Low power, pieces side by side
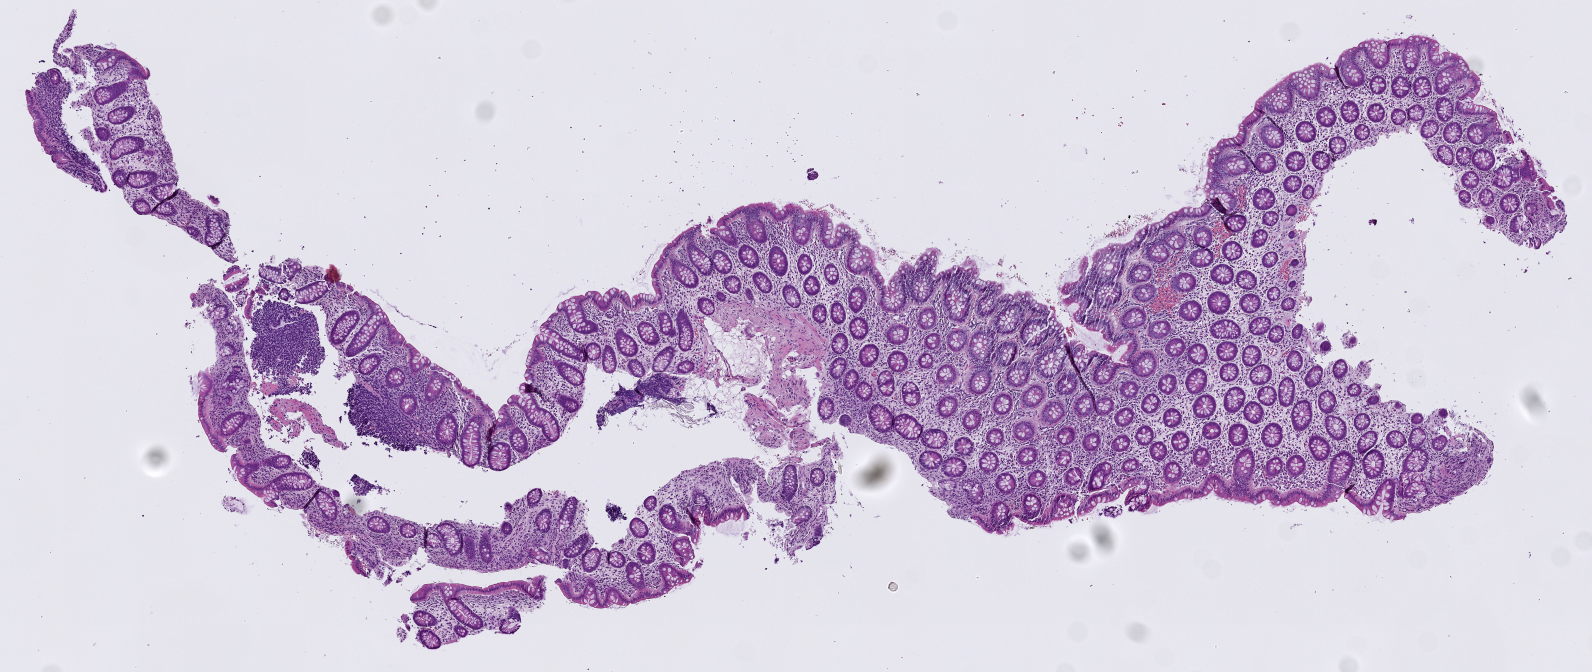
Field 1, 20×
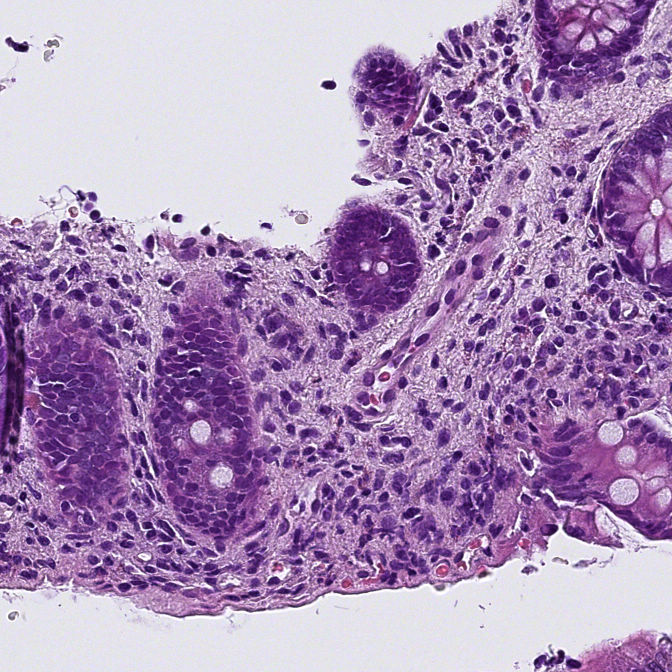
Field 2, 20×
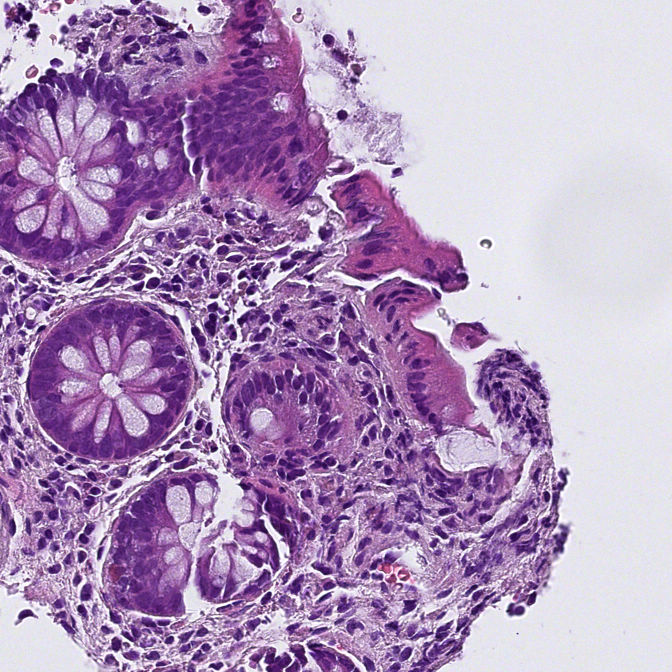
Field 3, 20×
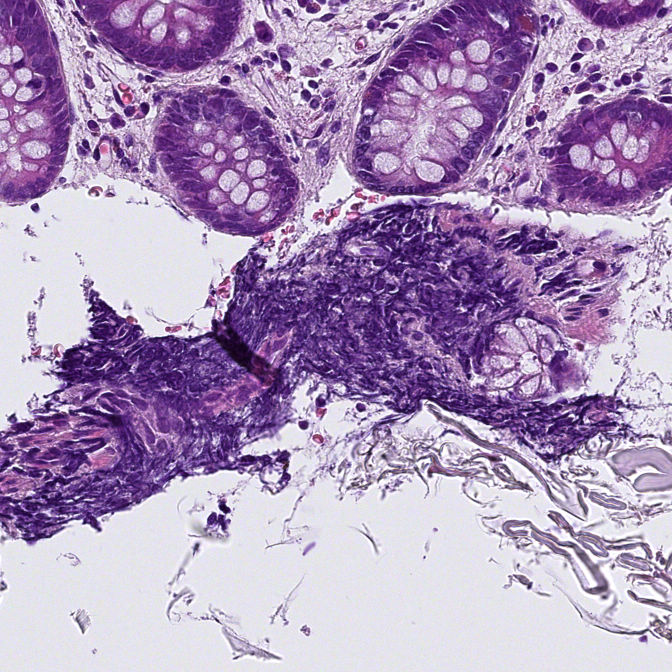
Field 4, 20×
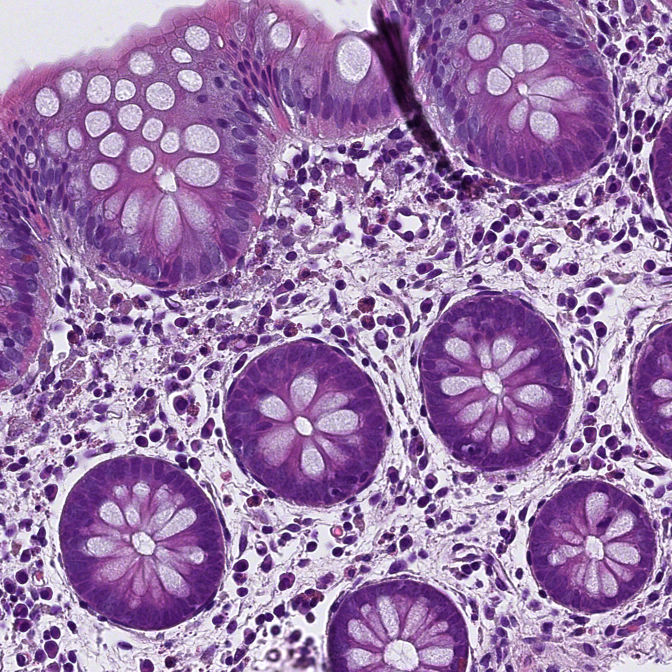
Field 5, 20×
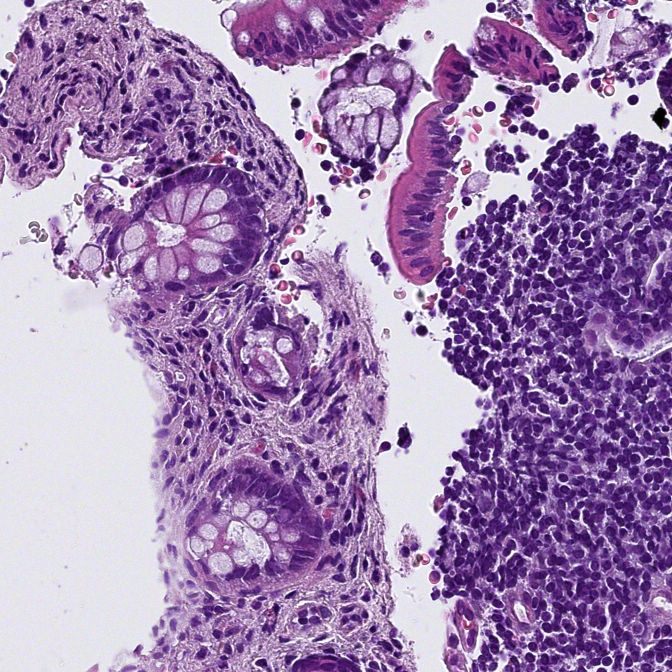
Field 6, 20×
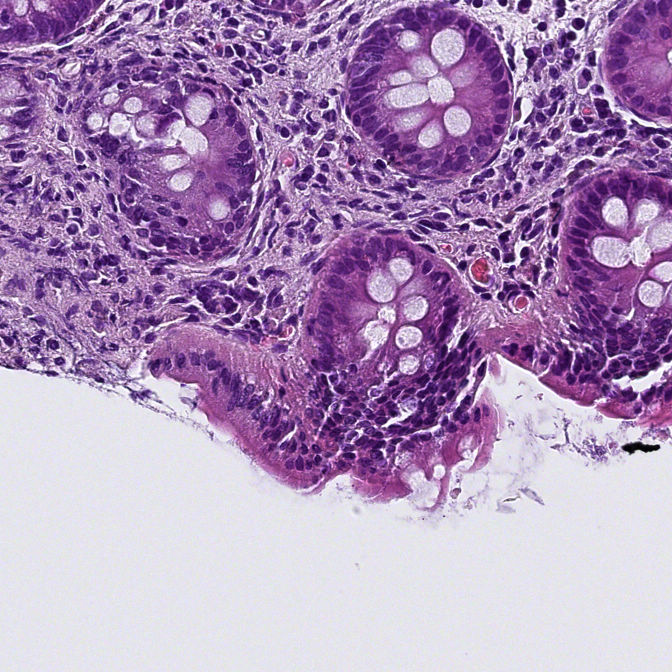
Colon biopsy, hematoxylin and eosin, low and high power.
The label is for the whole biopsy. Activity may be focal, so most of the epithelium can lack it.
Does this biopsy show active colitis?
Colonic mucosa without active inflammation.